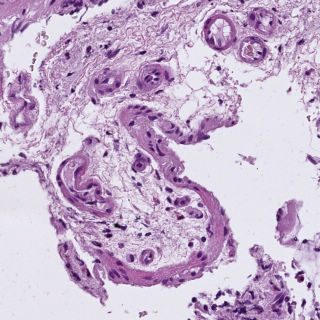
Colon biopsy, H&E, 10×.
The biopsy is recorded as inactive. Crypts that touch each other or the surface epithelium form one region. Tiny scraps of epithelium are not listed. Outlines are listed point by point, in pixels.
There is no epithelium in this field.